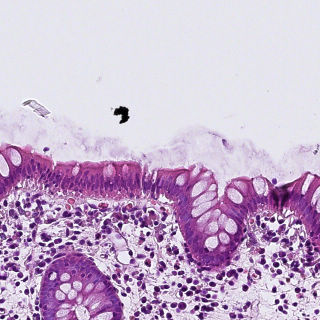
Colonic mucosa, H&E; the field is about 0.3 mm wide.
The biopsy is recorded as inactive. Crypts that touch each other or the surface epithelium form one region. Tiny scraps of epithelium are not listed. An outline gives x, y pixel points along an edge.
Epithelium:
0,148 0,202 19,185 50,194 115,201 164,198 174,210 187,246 201,265 212,270 232,260 247,221 259,212 293,214 319,245 319,176 305,174 282,184 263,176 237,177 225,184 220,195 219,180 203,166 169,169 132,161 64,162 28,147
45,272 39,292 43,319 123,319 124,307 115,287 89,258 67,255
Epithelium makes up about 35% of the tissue, in 2 regions, 2 cut by the border.